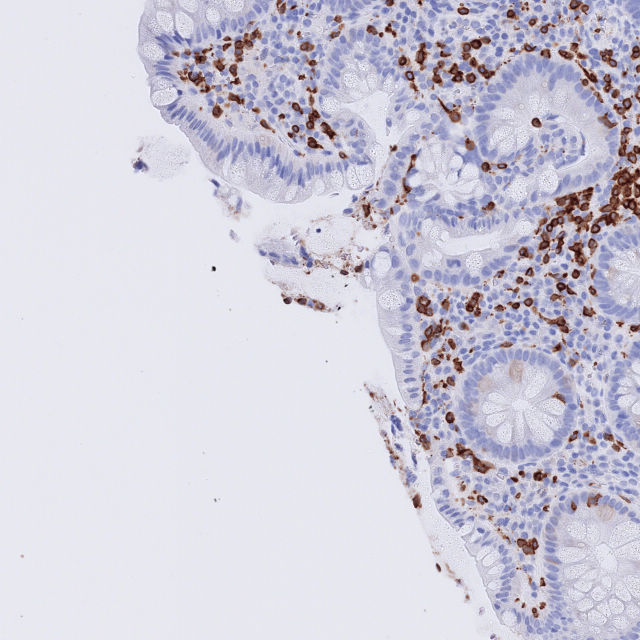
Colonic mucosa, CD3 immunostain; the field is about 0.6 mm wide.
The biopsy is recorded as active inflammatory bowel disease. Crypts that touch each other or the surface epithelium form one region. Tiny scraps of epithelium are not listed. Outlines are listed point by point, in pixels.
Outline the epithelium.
137,27 153,106 211,173 277,203 304,201 319,180 320,195 335,193 339,174 341,188 368,194 373,214 398,216 394,234 358,265 355,278 376,293 397,388 414,412 423,404 416,286 475,287 496,276 549,219 553,203 600,181 621,151 612,109 574,65 548,54 510,62 480,95 472,129 452,134 448,117 420,95 367,24 333,43 316,93 325,129 345,147 302,158 266,133 218,123 190,97 180,68 195,48 252,29 278,0 147,0; excluding 436,241 443,241 441,238 443,231 446,231 450,238 484,235 494,231 500,233 498,241 499,245 497,247 488,247 477,251 468,251 462,254 448,254 436,243; excluding 438,175 440,173 442,173 445,176 445,178 447,179 451,174 455,173 456,174 456,180 450,183 451,185 456,186 460,181 462,181 464,183 470,182 474,179 476,179 478,181 473,188 468,192 462,192 458,191 456,189 448,190 455,199 455,201 452,204 450,204 445,200 444,197 445,192 440,189 442,184 438,180; excluding 386,92 389,97 389,104 384,119 385,134 387,136 393,126 396,126 397,131 401,132 402,134 396,143 388,145 386,160 380,168 379,175 376,177 376,160 371,153 374,147 380,144 376,140 374,133 371,131 371,128 361,116 346,107 341,107 340,105 342,103 355,102 356,94 368,96 375,91
322,0 333,13 356,16 385,0
256,244 257,253 270,263 293,269 302,269 303,264 300,257 293,248 287,247 281,239 262,240
639,224 608,235 591,274 590,291 597,306 622,322 639,321 639,276 629,275 631,268 639,268
508,346 488,354 465,375 455,412 474,449 498,462 517,464 560,448 575,426 579,405 573,380 557,360 539,350; excluding 543,375 541,377 545,380 537,398 545,405 543,423 550,431 550,435 546,439 544,438 545,431 541,432 539,428 533,428 527,419 522,422 521,427 517,426 517,421 514,418 497,421 495,425 487,422 488,417 493,414 486,412 483,406 491,403 489,397 491,394 501,394 508,388 523,386 537,374
638,338 615,363 609,377 606,402 616,429 639,451
426,452 435,507 457,532 471,527 460,537 502,625 522,639 639,639 639,546 621,551 639,542 637,510 594,490 558,502 541,538 541,598 530,604 512,545 464,506; excluding 597,545 605,544 611,549 611,553 614,555 616,561 616,568 613,571 607,571 601,567 594,553 595,547
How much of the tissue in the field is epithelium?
About 50%.